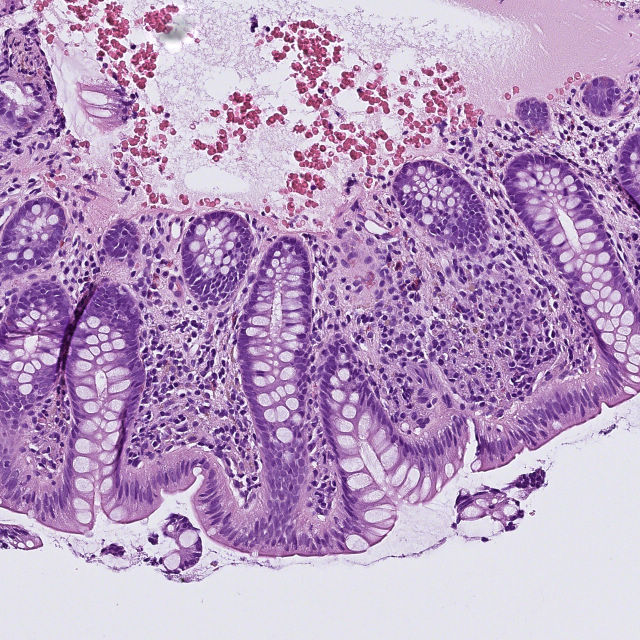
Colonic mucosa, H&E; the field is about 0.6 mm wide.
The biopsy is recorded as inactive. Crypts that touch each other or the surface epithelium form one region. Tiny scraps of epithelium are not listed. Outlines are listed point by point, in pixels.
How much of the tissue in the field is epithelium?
About 40%.
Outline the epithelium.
(0, 53) (0, 123) (16, 131) (30, 132) (46, 117) (50, 107) (48, 96) (39, 82) (13, 75)
(108, 80) (76, 90) (77, 104) (86, 120) (105, 132) (127, 121) (133, 100) (124, 84) (114, 85)
(522, 100) (516, 108) (516, 114) (522, 124) (535, 133) (546, 133) (551, 126) (551, 115) (547, 105) (537, 98)
(598, 77) (584, 89) (582, 102) (590, 113) (605, 119) (617, 113) (622, 92) (609, 77)
(49, 195) (42, 194) (24, 204) (4, 227) (0, 242) (0, 279) (8, 281) (45, 265) (63, 243) (67, 215)
(639, 300) (578, 175) (546, 153) (514, 159) (505, 170) (506, 192) (597, 345) (595, 371) (554, 385) (500, 423) (451, 410) (429, 429) (404, 435) (375, 397) (352, 347) (332, 343) (319, 372) (319, 396) (340, 500) (331, 517) (317, 522) (304, 516) (314, 290) (311, 259) (300, 240) (285, 236) (267, 251) (240, 319) (237, 360) (265, 482) (249, 510) (219, 467) (196, 451) (138, 470) (124, 467) (146, 380) (136, 302) (115, 284) (100, 282) (74, 309) (61, 284) (42, 276) (13, 299) (0, 328) (0, 507) (80, 534) (94, 526) (99, 512) (116, 524) (141, 521) (160, 507) (164, 494) (186, 491) (201, 475) (190, 497) (200, 526) (174, 513) (162, 529) (176, 545) (159, 559) (168, 572) (199, 562) (201, 532) (224, 548) (262, 558) (362, 554) (393, 529) (399, 503) (430, 502) (464, 467) (470, 422) (476, 442) (470, 465) (485, 472) (599, 415) (603, 404) (612, 408) (639, 393); excluding (63, 374) (68, 385) (74, 419) (67, 444) (66, 464) (59, 478) (52, 482) (42, 482) (33, 476) (21, 458) (26, 415) (48, 396)
(120, 219) (104, 236) (103, 252) (111, 262) (129, 268) (136, 262) (142, 236) (133, 221)
(229, 210) (198, 217) (181, 243) (181, 266) (189, 290) (209, 309) (225, 307) (233, 300) (254, 253) (254, 237) (248, 224)
(407, 163) (393, 182) (401, 209) (436, 241) (473, 256) (484, 252) (492, 229) (486, 206) (472, 186) (442, 163) (430, 159)
(638, 132) (632, 135) (622, 146) (619, 158) (616, 162) (616, 168) (620, 179) (620, 189) (629, 205) (639, 215)
(545, 472) (538, 467) (529, 473) (520, 474) (501, 489) (482, 485) (472, 494) (468, 491) (463, 493) (460, 489) (454, 503) (456, 519) (450, 526) (455, 530) (461, 521) (478, 520) (488, 516) (499, 523) (498, 530) (491, 532) (492, 536) (514, 531) (518, 527) (518, 521) (525, 515) (525, 511) (520, 507) (521, 501) (547, 484)
(0, 522) (1, 549) (6, 550) (9, 548) (16, 549) (22, 547) (29, 551) (39, 549) (43, 546) (43, 541) (25, 527) (18, 524)